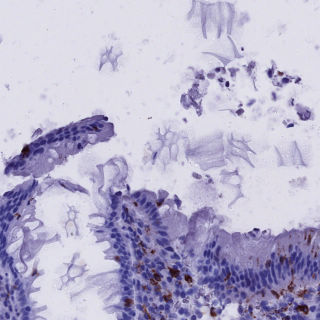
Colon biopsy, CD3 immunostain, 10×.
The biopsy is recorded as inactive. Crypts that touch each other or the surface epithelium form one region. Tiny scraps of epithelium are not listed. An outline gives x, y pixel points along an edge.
Epithelium makes up about 45% of the tissue, in 1 region, 1 cut by the border.
Epithelium:
(8, 169) (11, 174) (32, 179) (0, 194) (0, 262) (11, 276) (19, 319) (47, 319) (47, 305) (33, 295) (41, 291) (36, 281) (44, 275) (38, 256) (52, 241) (38, 215) (38, 201) (52, 192) (92, 199) (94, 207) (87, 226) (96, 244) (104, 247) (105, 260) (114, 266) (85, 281) (88, 290) (98, 289) (105, 312) (115, 319) (135, 319) (130, 252) (119, 224) (124, 201) (147, 221) (162, 252) (183, 255) (198, 280) (222, 300) (244, 302) (319, 284) (319, 227) (258, 239) (229, 231) (205, 207) (187, 214) (163, 190) (133, 188) (131, 170) (112, 160) (90, 174) (91, 190) (69, 180) (38, 182) (37, 178) (76, 155) (111, 141) (113, 125) (102, 116) (75, 122) (33, 141)